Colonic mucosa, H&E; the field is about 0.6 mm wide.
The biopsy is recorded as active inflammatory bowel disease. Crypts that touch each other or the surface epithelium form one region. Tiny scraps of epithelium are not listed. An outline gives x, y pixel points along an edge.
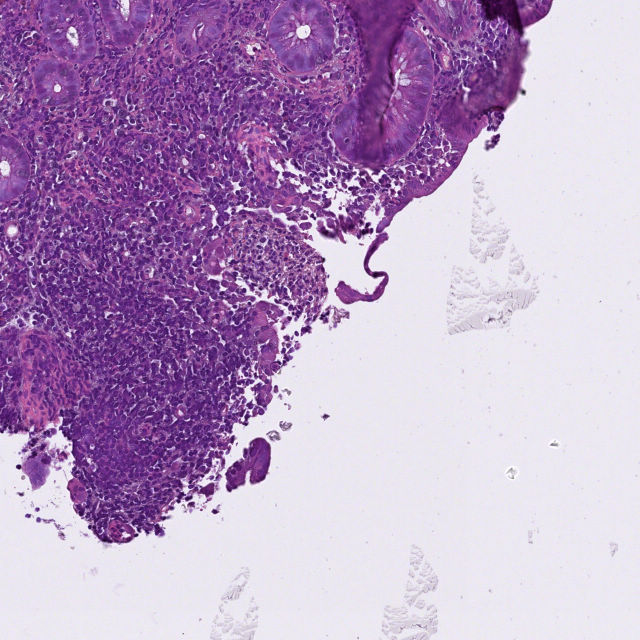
Epithelium:
79,0 54,0 42,16 42,28 59,59 41,63 34,74 34,90 39,101 53,109 77,99 79,81 72,65 89,60 96,51 91,13
98,0 103,26 115,45 133,43 146,28 151,16 152,0
222,0 185,0 172,17 169,27 174,44 184,56 200,57 222,37 228,22 228,7
288,0 270,23 268,43 282,65 303,75 331,58 336,43 330,11 320,2
410,29 388,37 366,82 334,120 337,147 353,162 386,165 402,157 419,136 435,67 428,45
486,115 469,113 453,100 450,100 443,108 441,120 450,143 450,151 445,161 439,162 429,171 409,178 398,193 387,200 384,216 376,229 377,236 369,247 363,262 364,269 373,278 381,277 382,280 372,294 366,292 361,294 340,281 334,291 344,303 357,300 372,301 382,294 388,276 383,271 371,271 368,262 377,248 388,239 384,229 393,217 414,198 432,194 452,175 459,166 469,144 485,127 488,119
414,0 435,29 453,40 472,34 480,18 474,0
554,0 536,0 527,11 517,18 518,24 524,28 543,19 551,9
0,136 0,202 5,203 17,198 26,189 32,173 32,161 15,139
215,238 202,247 201,261 208,274 220,276 224,271 224,262 229,256 230,250 223,240
268,301 256,302 248,313 244,325 253,344 260,350 256,404 262,409 268,406 272,397 272,378 279,368 279,355 282,348 274,330 281,309 278,305
42,454 28,457 21,466 22,470 28,476 31,485 35,489 44,485 46,477 49,473 44,462 45,457
74,477 68,482 67,489 74,505 77,508 80,508 89,501 90,495 83,482
262,437 252,441 243,450 241,457 228,468 225,474 226,488 230,492 239,487 240,479 266,478 271,464 272,450 270,444
Epithelium makes up about 20% of the tissue, in 14 regions, 7 cut by the border.